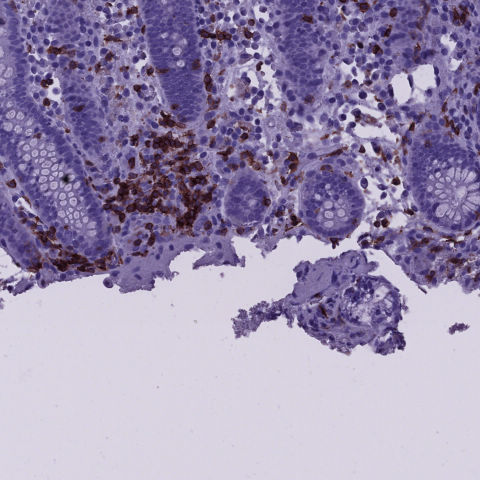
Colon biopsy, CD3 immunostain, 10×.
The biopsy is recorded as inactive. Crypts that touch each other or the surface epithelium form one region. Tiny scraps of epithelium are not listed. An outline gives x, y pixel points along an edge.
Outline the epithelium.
0,0 0,152 52,236 78,255 101,258 112,244 81,162 31,95 14,0
47,0 47,22 56,41 63,44 77,43 82,32 75,0
61,61 58,81 65,119 84,150 91,156 97,156 108,146 101,112 91,86 84,77 66,62
139,0 150,59 167,105 180,125 193,127 206,100 194,0
276,0 285,77 302,101 312,103 319,97 323,74 317,52 319,0
395,0 398,5 395,30 403,35 405,39 414,40 420,34 424,0
430,119 411,142 407,181 431,223 461,232 479,221 479,163
0,184 0,248 26,270 37,270 42,255
251,172 244,172 234,180 225,200 225,212 239,225 260,221 270,203 266,186
312,169 306,174 299,194 305,226 315,236 325,239 351,234 364,213 360,190 351,179 330,167
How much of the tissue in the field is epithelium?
About 30%.